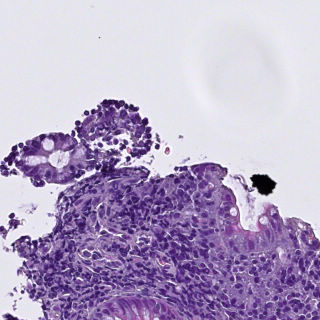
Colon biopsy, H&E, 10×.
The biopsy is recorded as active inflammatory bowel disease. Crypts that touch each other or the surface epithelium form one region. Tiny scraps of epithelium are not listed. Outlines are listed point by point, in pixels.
Epithelium:
(22, 149) (18, 167) (37, 183) (70, 183) (84, 174) (92, 157) (83, 141) (62, 132) (39, 135)
(194, 165) (194, 174) (214, 193) (214, 228) (232, 252) (246, 254) (281, 251) (288, 258) (303, 262) (312, 258) (319, 250) (319, 239) (310, 224) (296, 217) (283, 218) (273, 205) (264, 209) (253, 226) (244, 228) (240, 221) (237, 199) (233, 191) (223, 183) (228, 175) (227, 169) (212, 163)
(92, 316) (92, 319) (184, 319) (164, 301) (141, 295) (113, 298)
Epithelium makes up about 20% of the tissue, in 3 regions, 2 cut by the border.